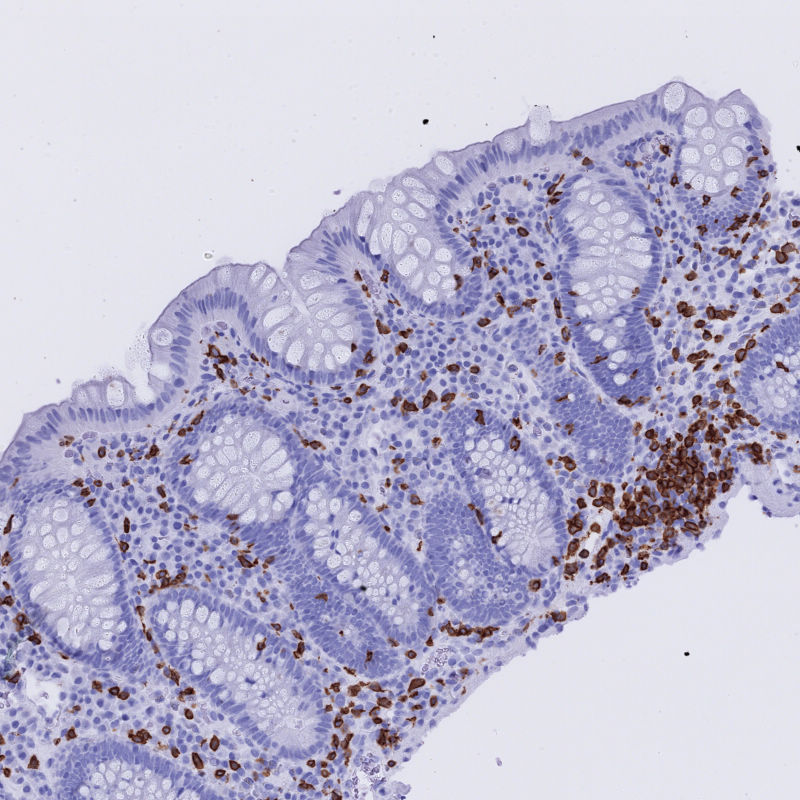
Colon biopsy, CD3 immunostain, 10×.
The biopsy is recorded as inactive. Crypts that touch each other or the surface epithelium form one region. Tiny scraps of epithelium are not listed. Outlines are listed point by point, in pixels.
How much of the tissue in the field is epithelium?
About 55%.
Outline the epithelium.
757,105 740,89 715,99 670,80 569,119 528,118 353,195 289,251 280,270 264,261 227,262 192,282 147,331 150,399 120,373 92,378 27,412 0,456 1,563 31,625 71,661 157,684 159,664 133,609 113,527 67,466 65,444 89,431 149,427 171,414 196,378 204,328 216,321 230,323 264,363 302,385 334,388 362,377 379,342 356,276 362,263 413,312 446,322 474,315 486,293 485,269 460,236 456,214 489,182 557,161 578,165 549,213 563,251 560,309 592,381 532,321 517,324 510,350 585,475 621,476 633,438 620,408 647,405 658,381 651,320 664,249 643,197 602,157 643,132 672,132 675,206 705,241 729,241 761,207 774,167
799,309 747,344 735,375 741,405 759,426 784,438 799,438
164,452 180,502 269,568 313,644 368,680 403,668 401,652 431,639 440,607 475,626 508,626 571,554 568,505 544,458 476,403 440,423 464,492 429,502 421,555 263,403 226,397 186,421
158,595 147,622 171,670 275,760 301,764 325,752 334,707 287,638 198,587
53,773 58,799 227,799 193,771 112,736 68,744